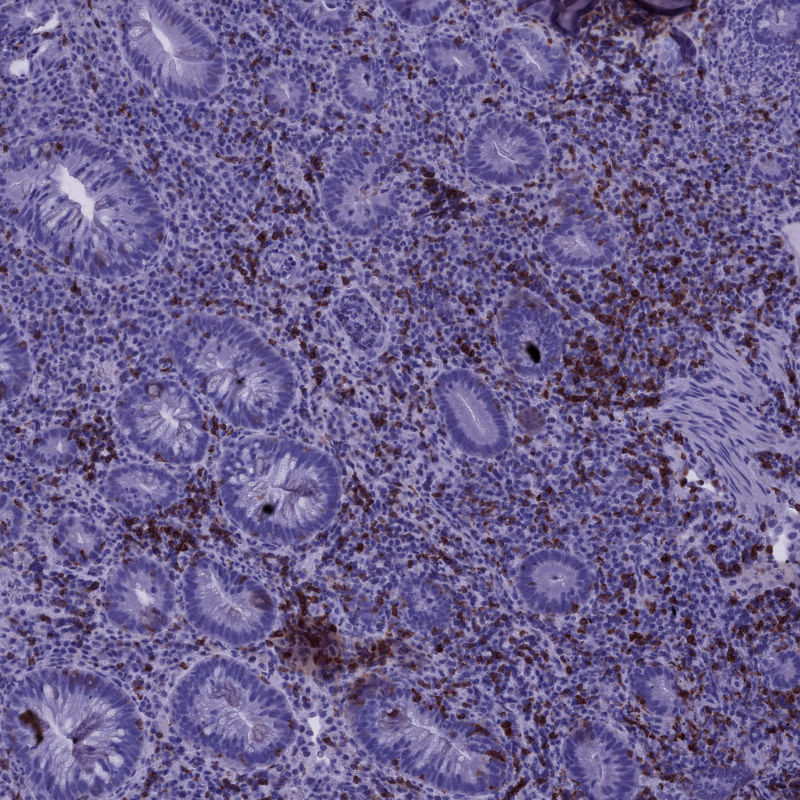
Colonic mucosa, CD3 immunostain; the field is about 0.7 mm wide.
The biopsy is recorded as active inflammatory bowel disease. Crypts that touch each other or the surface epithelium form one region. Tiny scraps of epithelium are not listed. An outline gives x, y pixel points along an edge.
Epithelium makes up about 25% of the tissue, in 33 regions, 11 cut by the border.
Epithelium:
85,0 16,0 0,12 0,46 6,52 0,62 0,84 20,85 49,72 64,52 68,33 59,24 47,29 43,26 52,18 66,21
97,0 112,13 130,65 163,95 206,99 222,84 224,55 172,0
278,69 265,79 262,90 264,104 275,115 298,121 309,110 308,83 299,70
280,0 300,25 319,35 333,36 343,31 351,19 351,0
354,55 338,67 336,77 347,105 361,113 374,113 382,108 387,99 388,76 378,60 366,55
384,0 397,16 413,26 427,26 437,22 448,12 454,1
427,46 426,59 443,79 459,86 478,86 484,82 487,63 474,44 460,37 447,36
480,121 466,152 465,162 472,175 495,185 518,185 543,167 546,147 528,125 505,115
503,32 497,43 497,54 503,68 521,86 533,92 546,92 563,80 568,58 560,48 528,28 510,28
516,0 520,9 538,14 553,27 564,20 584,19 594,5 594,0
754,8 750,17 750,30 757,43 766,47 781,47 799,41 799,0 763,0
0,159 0,216 85,276 133,276 160,250 164,217 126,159 89,137 47,134; excluding 63,168 66,168 69,174 77,179 84,186 86,195 93,200 94,208 93,218 91,220 82,213 81,205 70,199 68,195 62,191 61,176
359,137 332,162 322,187 322,201 333,226 347,235 367,237 396,220 404,195 399,191 365,193 371,172 387,162 394,149 374,138
568,185 558,193 558,219 545,235 543,246 563,265 602,268 614,260 616,232 597,210 588,188
0,304 0,404 19,396 32,377 26,344
121,395 115,415 137,449 172,464 192,464 203,458 209,443 206,415 186,389 172,380 150,379
170,329 167,353 231,424 258,429 287,414 296,396 295,376 287,361 239,318 192,313
444,373 434,384 433,394 453,444 480,458 505,451 511,441 510,427 491,390 469,371
512,298 499,318 500,344 506,360 522,376 548,376 561,360 558,319 545,306 525,295
0,493 0,544 17,540 21,536 24,528 24,512 16,502
81,440 74,431 56,427 34,437 24,452 30,461 38,465 61,467 75,463 80,453
105,487 108,500 133,516 148,517 164,511 178,497 178,483 173,475 139,463 114,470
239,443 223,455 219,474 223,507 245,532 286,545 332,521 341,476 327,455 289,439
63,520 52,535 55,553 68,564 85,566 95,562 105,545 103,531 88,520 78,517
131,558 107,580 103,608 117,629 154,635 170,622 175,588 159,565 145,558
195,559 184,577 189,621 205,635 231,646 263,639 276,619 276,605 268,592 248,576 208,557
411,577 404,584 401,595 407,622 419,631 444,629 452,616 450,598 436,584
520,565 516,586 532,610 544,615 564,616 576,612 588,601 593,589 592,576 586,565 575,556 556,550 542,550
33,671 9,697 3,718 6,746 32,789 49,799 114,792 133,774 144,746 129,697 84,671
199,663 170,699 171,719 181,735 230,766 253,768 277,760 296,730 284,697 237,662 214,656
348,697 350,730 380,764 444,793 479,796 504,783 503,748 475,720 387,681 359,683
585,723 565,741 562,751 572,781 585,799 629,799 638,781 632,751 607,726
637,665 629,673 629,682 641,707 657,717 673,718 678,715 682,688 676,673 655,661